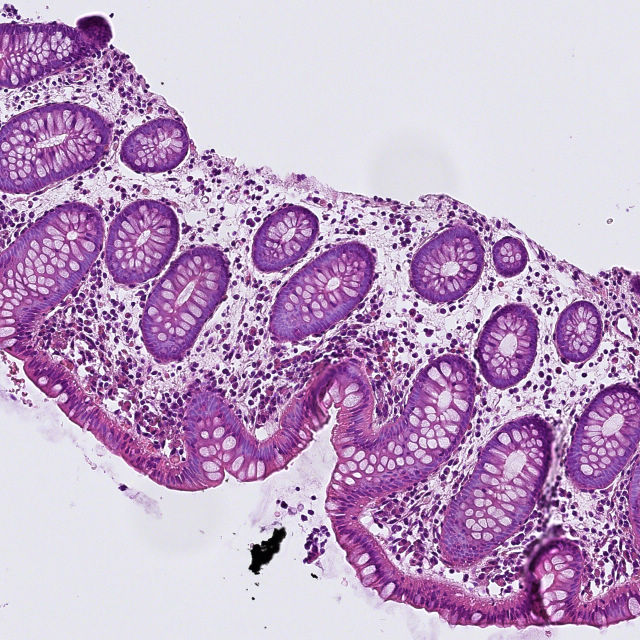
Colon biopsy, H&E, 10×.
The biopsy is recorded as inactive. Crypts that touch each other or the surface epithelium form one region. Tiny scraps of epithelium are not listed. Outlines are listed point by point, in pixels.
Epithelium:
108,121 93,108 72,102 15,115 0,129 0,190 25,195 92,170 110,146
109,24 99,16 75,26 0,23 0,90 33,84 92,56 112,37
180,121 159,117 140,125 121,146 124,163 142,175 175,169 186,158 191,144 187,129
0,254 0,348 23,363 27,377 70,421 155,483 170,490 196,492 220,485 227,474 243,483 262,481 286,468 329,422 332,407 336,410 332,444 337,461 326,489 325,510 346,560 362,585 380,598 435,612 453,626 480,628 570,624 600,629 639,616 639,580 592,601 582,599 585,560 568,539 554,539 537,551 523,574 519,592 501,601 485,601 448,582 400,570 364,526 362,515 370,503 427,481 463,441 472,424 478,391 476,372 464,358 444,355 431,361 415,379 400,415 382,427 374,424 374,398 367,378 349,362 331,367 295,397 277,429 260,440 223,398 201,391 187,406 186,456 175,462 157,455 106,413 71,373 39,347 36,330 47,314 75,291 104,246 105,264 117,283 134,286 161,276 143,306 141,339 156,360 178,362 227,299 231,273 225,255 206,245 171,262 180,239 180,223 168,205 153,199 131,203 107,231 90,205 63,203 31,224
304,206 287,204 265,219 252,244 252,262 257,269 267,274 277,273 295,265 309,252 319,236 320,224 316,215
367,246 343,242 295,273 272,305 272,337 278,342 298,342 320,336 348,318 375,280 377,261
465,225 454,225 436,235 411,262 410,283 430,303 459,300 481,279 486,262 484,247 476,232
506,236 494,245 492,258 498,273 504,277 514,277 524,270 530,258 526,246 521,240 513,236
523,304 509,304 499,309 477,340 474,355 480,371 490,385 500,390 526,378 539,351 538,320
586,300 569,305 557,320 554,341 561,358 568,363 590,360 602,342 604,323 601,312
626,383 601,391 577,420 565,472 580,490 593,492 609,486 636,451 639,392
540,417 509,421 479,452 441,524 439,547 448,565 466,569 487,558 534,509 553,463 554,434
639,456 630,472 630,484 628,487 630,520 639,548
Epithelium makes up about 50% of the tissue, in 13 regions, 5 cut by the border.